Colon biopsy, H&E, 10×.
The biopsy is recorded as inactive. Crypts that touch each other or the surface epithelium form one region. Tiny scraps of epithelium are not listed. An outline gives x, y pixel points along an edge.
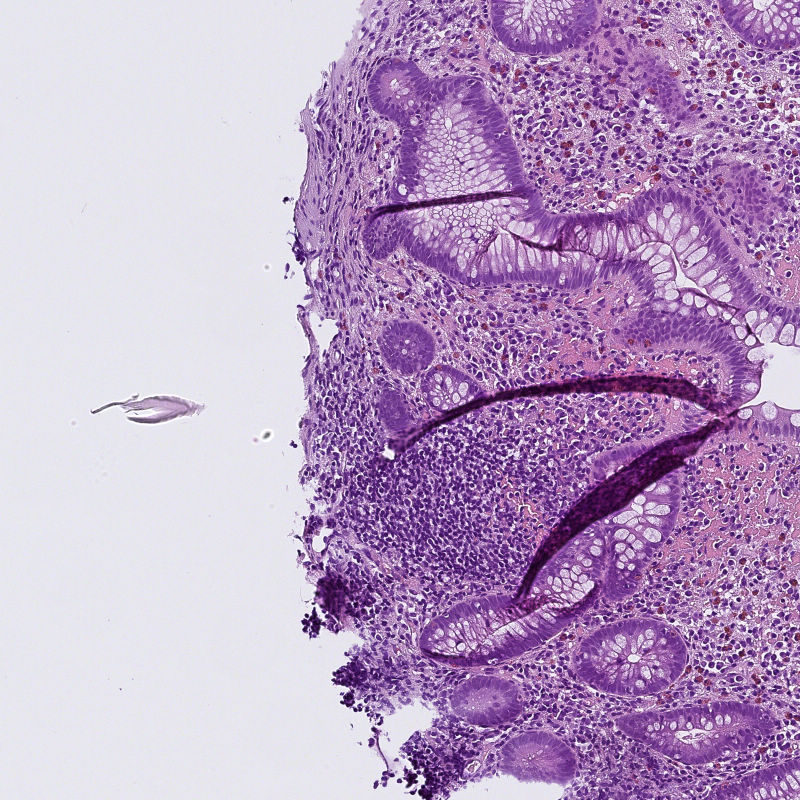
Epithelium makes up about 35% of the tissue, in 13 regions, 4 cut by the border.
Epithelium:
393,58 367,90 401,134 389,201 361,235 371,258 405,253 471,288 540,284 575,293 620,284 632,305 613,331 619,345 695,349 723,371 721,399 692,410 671,437 594,461 591,491 543,540 515,592 462,602 423,630 425,657 466,669 519,657 599,599 633,594 677,521 680,468 711,440 799,444 799,409 776,406 770,417 763,402 750,403 764,372 751,353 767,328 777,344 796,346 799,305 772,295 714,216 677,188 642,191 611,211 550,211 479,79 433,76
490,0 496,36 524,55 580,49 595,34 600,16 595,0
642,50 635,57 640,84 664,115 674,121 686,120 691,106 677,72 657,53
716,0 730,27 753,46 771,51 799,46 799,0 772,0 762,4 762,9 754,5 754,0
733,161 728,166 728,190 754,219 764,220 774,198 769,185 757,170
394,320 382,330 377,343 390,368 409,376 432,360 436,353 435,339 415,321
419,388 423,402 440,416 463,411 482,393 481,386 469,375 449,365 439,365 428,371
387,390 377,402 379,417 390,434 403,439 409,434 412,418 402,396 393,390
688,652 668,625 635,618 590,634 581,643 574,666 584,682 603,692 644,697 667,688 681,675
452,699 452,708 457,715 469,724 482,728 492,728 514,720 523,706 518,688 494,676 470,679
502,749 503,772 522,782 565,785 579,772 569,747 546,731 513,738
776,719 769,710 747,702 715,700 674,710 633,713 621,718 618,725 625,734 686,765 699,766 759,743 774,730
799,758 724,783 708,799 799,799